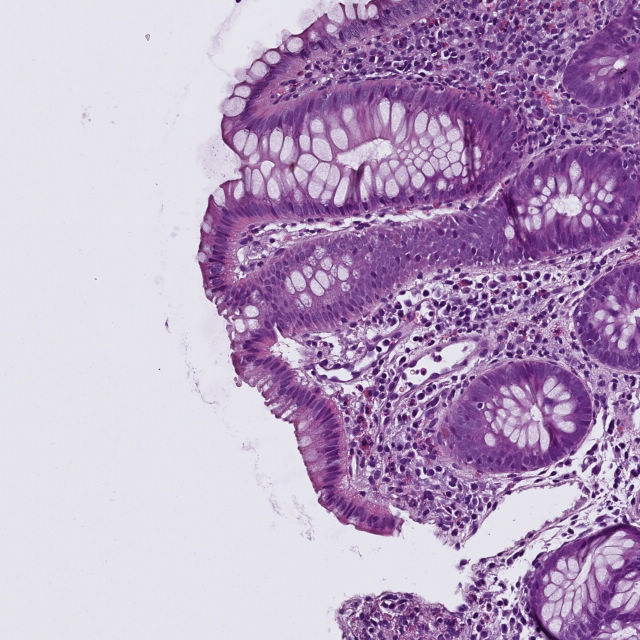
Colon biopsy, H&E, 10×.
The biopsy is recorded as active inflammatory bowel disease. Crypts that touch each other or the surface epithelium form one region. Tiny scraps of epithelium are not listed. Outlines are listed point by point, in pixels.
Epithelium:
441,0 344,6 340,18 319,17 244,71 229,97 241,108 221,121 238,176 209,198 197,253 208,299 227,322 234,369 294,427 318,501 344,525 383,537 400,530 399,518 347,482 342,416 273,349 279,338 343,329 437,270 507,271 608,247 639,208 639,176 622,157 580,146 539,160 467,214 308,239 237,274 237,239 250,224 453,202 487,192 519,165 525,132 512,112 451,89 373,80 267,104 310,60 419,19
639,0 628,0 611,24 573,55 564,71 564,84 579,100 600,108 637,89
585,386 553,363 530,360 493,369 453,405 438,443 451,460 481,475 547,468 575,450 590,430 594,412
639,261 592,285 573,314 585,350 600,363 639,372
639,528 621,523 566,543 535,573 527,610 546,639 639,639
Epithelium makes up about 55% of the tissue, in 5 regions, 4 cut by the border.